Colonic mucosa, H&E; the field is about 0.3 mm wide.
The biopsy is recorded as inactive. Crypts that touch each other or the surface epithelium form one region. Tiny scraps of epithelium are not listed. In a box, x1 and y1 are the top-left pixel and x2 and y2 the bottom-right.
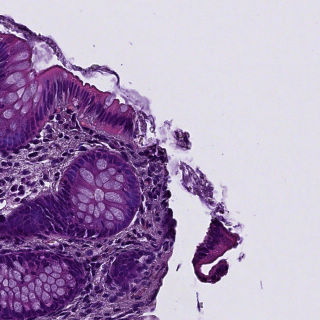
Epithelium:
x1=0 y1=31 x2=143 y2=154
x1=0 y1=250 x2=86 y2=319
x1=0 y1=149 x2=142 y2=241
x1=111 y1=250 x2=140 y2=287
x1=192 y1=220 x2=238 y2=284
Epithelium makes up about 50% of the tissue, in 5 regions, 3 cut by the border.